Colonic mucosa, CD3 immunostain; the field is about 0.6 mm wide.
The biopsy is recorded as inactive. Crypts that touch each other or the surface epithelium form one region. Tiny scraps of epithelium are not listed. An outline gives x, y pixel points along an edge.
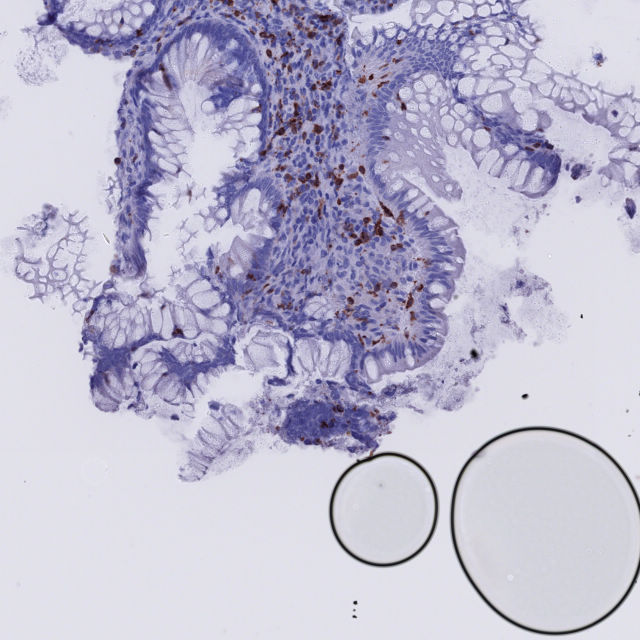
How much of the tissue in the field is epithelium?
About 55%.
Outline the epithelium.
639,97 562,84 557,71 531,80 544,40 539,22 522,11 529,0 414,0 408,24 356,26 347,66 384,74 359,117 366,178 420,257 409,328 368,347 338,324 344,302 325,279 288,315 261,301 288,211 280,185 260,172 273,87 239,27 195,21 132,80 142,177 130,239 115,246 108,278 69,275 51,258 42,276 41,260 21,252 14,273 35,286 31,299 74,298 92,348 89,392 103,413 126,407 143,415 150,398 193,406 214,380 239,368 261,374 268,391 319,376 370,389 428,369 451,336 449,308 468,259 459,224 438,203 463,196 451,154 464,152 530,201 544,199 564,173 547,141 560,111 610,136 615,145 601,174 636,191; excluding 193,85 200,99 198,111 213,122 215,134 219,137 231,134 236,136 231,149 235,158 234,168 225,173 213,188 213,203 202,213 203,223 209,233 226,227 239,229 242,233 233,238 227,249 222,250 215,243 206,249 200,260 186,262 183,265 186,282 176,287 173,299 161,296 154,288 134,293 122,289 120,285 137,283 149,275 147,242 153,236 153,223 166,208 164,196 157,191 157,187 175,184 186,172 184,157 187,147 182,136 193,136 195,127 183,95 187,87
42,25 90,51 131,49 151,31 168,0 122,0 115,5 96,5 86,19 80,15 87,5 83,0 47,0
236,404 214,401 209,406 209,418 215,427 203,427 193,438 187,453 192,475 206,475 215,464 239,452 244,437 243,412
282,427 285,437 292,443 349,435 372,448 386,434 390,422 383,413 367,407 337,406 301,399 291,406